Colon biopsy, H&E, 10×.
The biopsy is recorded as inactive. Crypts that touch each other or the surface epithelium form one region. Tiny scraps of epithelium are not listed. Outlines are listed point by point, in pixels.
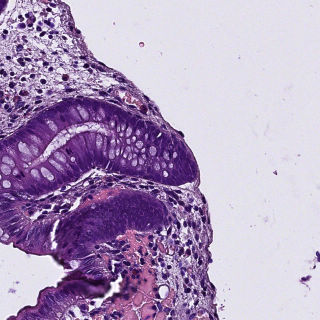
Epithelium makes up about 45% of the tissue, in 1 region, 1 cut by the border.
Epithelium:
183,141 130,111 85,96 43,109 0,140 0,243 50,256 66,271 33,305 9,319 64,319 84,301 101,298 111,281 94,247 128,232 154,232 169,219 154,197 127,190 59,220 31,220 24,205 89,171 173,187 190,183 199,166